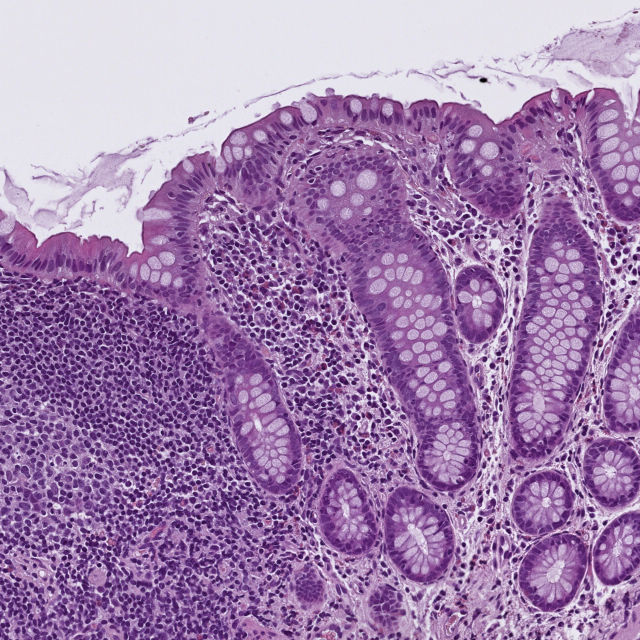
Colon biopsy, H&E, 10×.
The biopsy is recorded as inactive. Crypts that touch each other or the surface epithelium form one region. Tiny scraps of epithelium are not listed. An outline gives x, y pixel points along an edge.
Epithelium:
639,91 630,114 621,96 610,88 573,94 558,86 534,96 502,121 458,102 422,99 403,103 375,93 311,94 233,130 218,155 207,151 179,163 142,211 139,251 130,251 126,244 108,236 84,238 68,231 40,241 0,208 0,260 15,270 48,280 100,277 126,293 197,312 223,368 237,447 254,480 279,495 300,476 304,461 301,440 275,375 253,343 208,299 207,274 197,245 204,198 221,190 243,203 263,205 281,182 288,146 303,131 323,126 366,127 430,140 446,158 467,199 489,216 504,220 519,210 525,197 526,170 520,143 526,138 541,139 568,124 582,136 607,208 631,224 639,221
343,144 310,164 293,186 291,203 320,242 343,260 353,298 417,435 419,471 434,488 451,493 473,479 481,456 478,411 456,328 471,342 488,340 504,314 503,291 489,270 470,266 457,277 452,301 441,261 411,219 407,179 396,157 379,143
565,196 543,205 508,388 509,434 529,462 545,459 565,436 603,311 597,254
639,309 623,325 604,380 604,417 623,434 639,432
340,470 324,488 318,508 319,526 331,546 346,555 359,556 373,548 378,535 377,520 357,476
402,487 385,507 385,549 407,579 426,586 448,570 456,538 446,513 419,491
553,471 534,474 514,494 511,514 523,531 534,536 563,527 574,509 575,497 569,482
603,438 594,442 584,455 583,481 603,507 616,510 630,504 639,494 639,456 625,443
307,564 295,573 294,592 301,603 314,606 323,600 326,587 313,566
389,585 376,587 371,592 366,605 370,624 381,635 392,633 398,629 405,614 402,595
577,536 561,534 539,542 522,563 519,586 526,597 545,612 561,610 580,590 589,551
638,512 629,512 615,519 594,546 594,569 606,586 612,587 628,580 639,569
Epithelium makes up about 40% of the tissue, in 12 regions, 4 cut by the border.